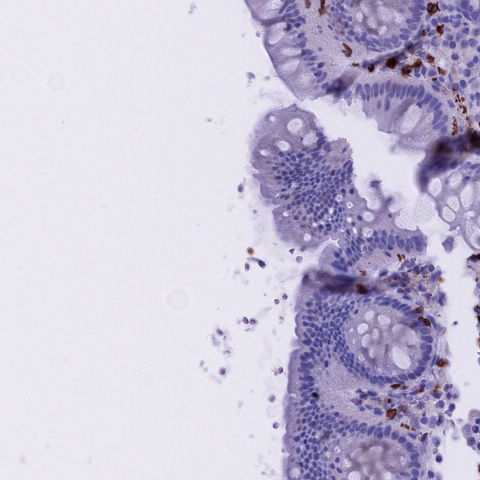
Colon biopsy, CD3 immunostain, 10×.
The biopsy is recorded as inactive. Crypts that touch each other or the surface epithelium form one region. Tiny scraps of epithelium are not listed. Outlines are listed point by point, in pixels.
Epithelium:
243,0 262,30 273,72 296,98 358,106 398,148 423,155 415,173 418,191 433,204 447,238 461,240 469,261 479,262 479,161 469,157 442,101 420,83 365,76 338,60 358,48 378,52 407,41 422,21 425,0 323,0 318,14 305,0
272,109 254,133 254,177 278,238 301,253 319,253 294,298 282,403 284,479 421,479 418,447 398,428 359,414 345,394 399,386 427,370 435,343 429,321 373,275 423,254 429,237 399,221 399,200 379,181 366,184 366,195 359,190 349,145 330,138 312,112 296,104
Epithelium makes up about 65% of the tissue, in 2 regions, 2 cut by the border.